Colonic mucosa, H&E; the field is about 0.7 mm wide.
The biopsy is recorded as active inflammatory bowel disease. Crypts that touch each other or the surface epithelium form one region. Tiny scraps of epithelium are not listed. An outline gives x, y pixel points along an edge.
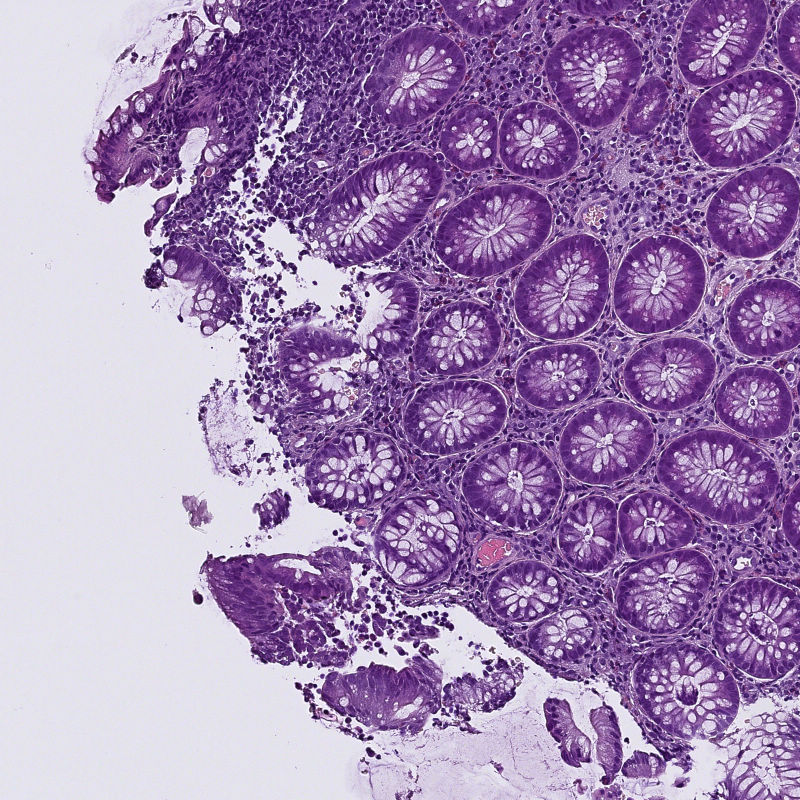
Epithelium:
187,20 183,24 182,38 172,46 156,81 134,93 126,101 125,107 119,106 100,131 88,163 95,191 104,201 110,201 118,189 149,179 157,190 167,187 173,180 173,175 168,172 157,177 155,175 160,164 149,153 140,153 124,165 122,162 126,147 144,134 147,123 161,108 172,77 196,40 193,26
222,101 206,101 189,107 174,120 175,135 169,145 173,150 171,160 175,167 181,163 179,151 189,133 193,130 206,132 207,143 195,170 195,179 202,185 242,158 246,150 245,111
203,8 209,21 220,26 227,18 233,20 241,16 250,0 204,0
433,30 413,28 392,40 367,80 368,102 385,122 406,126 431,116 464,80 462,52
439,0 450,18 462,29 478,37 506,27 521,13 528,0
579,142 569,123 546,106 524,104 499,124 491,112 473,104 451,118 440,146 466,171 491,166 500,157 515,173 546,181 572,168
568,34 546,62 548,82 567,112 585,126 600,128 627,108 631,134 643,137 655,129 670,95 657,78 639,85 643,59 630,36 613,27 586,27
570,8 578,14 584,16 601,16 622,10 635,0 565,0
699,0 681,32 678,64 691,84 717,86 694,106 688,133 704,161 719,168 736,168 769,154 786,140 796,117 796,101 788,84 772,72 753,70 731,78 755,56 766,33 769,14 765,3
799,2 782,18 777,40 782,62 799,76
175,193 161,197 152,205 155,213 144,224 144,231 148,236 151,233 150,230 166,213 170,205 174,201 176,197
169,248 147,273 148,284 156,288 171,279 193,291 193,311 199,318 200,328 212,332 219,330 241,310 243,301 240,293 203,256 185,247
424,153 408,151 368,164 304,221 308,241 342,268 393,251 437,198 444,176
545,198 523,185 484,188 448,213 435,250 452,270 467,276 502,273 545,241 553,219
593,238 583,234 566,238 526,271 518,283 515,308 527,329 560,341 587,331 597,321 609,292 610,264
676,238 650,237 628,254 619,269 615,309 635,331 671,329 686,321 701,302 707,277 695,250
782,168 747,171 714,197 706,222 719,248 738,258 755,259 781,246 799,208 798,184
412,282 396,273 373,278 388,303 375,328 357,340 309,325 280,344 279,366 295,399 288,412 313,422 368,410 381,367 404,351 415,331 420,294; excluding 362,354 363,361 356,368 350,369 346,374 349,378 349,385 358,388 353,401 349,401 344,393 331,388 326,389 323,386 321,376 324,365 343,359 350,354
492,386 447,381 428,387 407,408 407,435 423,450 442,456 486,442 499,432 507,415 502,396
487,307 474,301 460,301 440,309 416,339 417,363 442,376 455,376 488,364 498,351 502,333 495,315
595,353 580,344 564,344 537,350 522,363 517,372 517,386 521,395 534,405 547,410 582,401 597,384 600,374
699,341 674,337 638,351 624,370 631,395 662,412 680,410 699,401 716,371 711,353
732,373 718,390 715,400 721,419 735,430 756,439 771,439 783,434 792,417 793,402 782,378 760,367 740,368
783,279 751,285 730,310 728,327 742,352 755,357 772,356 799,343 799,288
288,493 278,488 271,492 266,500 254,505 252,510 259,515 261,530 273,529 288,518 291,497
393,441 363,430 344,432 330,440 305,471 310,501 336,512 354,512 389,500 408,473
448,497 434,492 406,497 378,524 375,552 395,587 418,589 438,581 461,555 468,531
483,454 463,478 463,492 470,505 513,528 533,530 543,524 562,491 560,476 547,455 523,442 504,444
575,503 558,529 567,561 596,573 621,551 640,558 616,592 620,617 656,637 684,629 701,608 714,576 704,555 683,548 695,532 684,509 653,491 632,496 619,509 601,496
630,405 605,402 585,410 567,427 560,454 575,477 605,485 644,463 655,436 647,418
663,454 658,467 662,482 687,504 725,524 738,526 755,519 778,486 772,462 727,432 701,430 683,436
799,483 788,499 783,515 784,532 799,551
360,558 343,547 313,556 241,555 210,563 207,580 217,603 240,631 263,640 280,628 275,586 317,600 347,597 353,591 351,566
506,567 489,588 492,607 507,620 534,624 528,641 542,662 560,666 581,658 592,647 598,628 580,599 567,590 554,570 537,561
749,579 721,600 713,638 737,667 774,680 799,663 799,598 768,579
321,697 332,710 383,732 413,736 438,710 456,722 467,723 470,712 490,713 503,708 515,697 527,668 519,657 481,661 484,669 480,677 466,675 444,685 442,670 428,656 415,655 412,664 400,670 372,663 354,673 332,671
545,702 546,727 557,743 562,759 575,767 596,762 602,770 603,787 592,794 592,799 619,799 620,792 614,786 619,775 631,780 652,779 664,771 665,758 653,752 638,751 630,759 624,758 622,733 613,711 593,710 589,720 596,736 593,741 576,724 567,700 554,697
648,654 634,674 637,701 644,713 678,738 718,742 740,706 737,685 729,671 712,654 690,643 666,644
798,719 779,719 774,714 768,714 766,723 774,728 761,730 767,739 763,753 773,765 781,783 779,789 773,791 757,773 758,763 753,759 745,762 745,769 737,774 733,770 727,773 723,781 725,799 799,799
Epithelium makes up about 50% of the tissue, in 39 regions, 11 cut by the border.